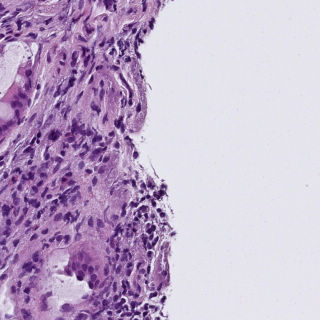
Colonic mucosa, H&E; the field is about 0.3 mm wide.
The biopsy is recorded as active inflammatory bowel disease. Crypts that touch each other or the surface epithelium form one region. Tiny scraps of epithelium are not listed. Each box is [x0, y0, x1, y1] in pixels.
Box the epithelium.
[0, 38, 42, 146]
[62, 242, 111, 305]
[0, 268, 23, 319]
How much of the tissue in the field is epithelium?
About 10%.